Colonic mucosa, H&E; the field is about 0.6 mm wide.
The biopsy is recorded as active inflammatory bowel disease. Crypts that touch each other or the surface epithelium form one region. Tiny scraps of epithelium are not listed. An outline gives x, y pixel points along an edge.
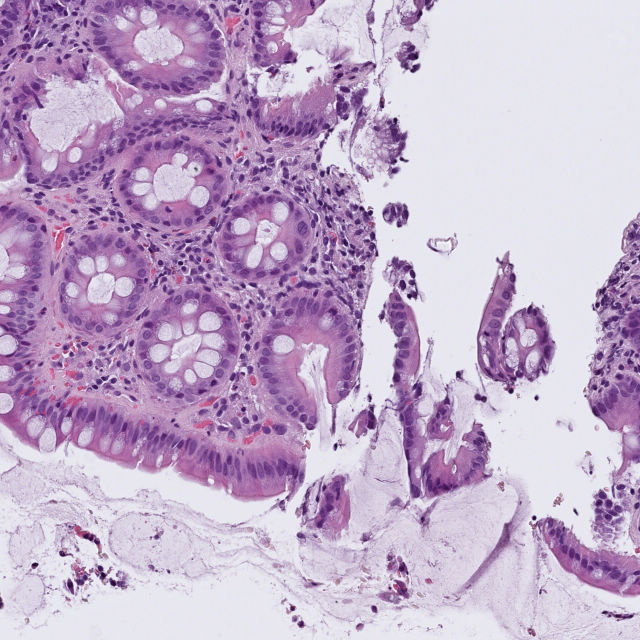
Epithelium makes up about 45% of the tissue, in 20 regions, 8 cut by the border.
Epithelium:
(97, 0) (89, 11) (88, 33) (125, 82) (114, 94) (121, 114) (92, 122) (63, 150) (46, 150) (31, 129) (31, 114) (42, 107) (50, 81) (82, 81) (86, 64) (40, 62) (28, 68) (0, 102) (0, 182) (21, 173) (30, 184) (61, 193) (88, 184) (124, 158) (117, 189) (131, 213) (164, 231) (198, 228) (228, 188) (218, 161) (185, 136) (146, 136) (157, 129) (215, 134) (229, 126) (229, 104) (202, 95) (219, 82) (226, 65) (222, 34) (201, 0); excluding (184, 157) (185, 160) (181, 164) (181, 168) (186, 171) (193, 171) (191, 177) (193, 186) (191, 190) (183, 197) (175, 200) (159, 199) (156, 191) (156, 175) (158, 171) (165, 166) (173, 165) (179, 156); excluding (137, 38) (151, 28) (167, 29) (179, 41) (182, 49) (172, 57) (150, 61) (139, 51)
(26, 0) (0, 0) (0, 56) (14, 43) (27, 9)
(378, 64) (372, 60) (355, 62) (345, 53) (332, 67) (329, 78) (318, 80) (305, 94) (278, 100) (255, 93) (247, 103) (246, 115) (270, 139) (297, 143) (315, 139) (350, 114) (367, 113) (364, 98) (369, 92) (369, 74) (375, 73)
(255, 65) (266, 68) (290, 63) (295, 54) (284, 38) (285, 31) (301, 26) (327, 0) (251, 0) (251, 59)
(375, 116) (372, 121) (374, 151) (379, 161) (393, 166) (403, 154) (407, 144) (406, 136) (400, 130) (396, 117) (389, 118) (385, 115) (378, 119)
(405, 42) (402, 45) (402, 50) (397, 54) (397, 58) (405, 70) (415, 73) (420, 69) (420, 65) (417, 63) (419, 53) (415, 45) (410, 42)
(436, 0) (414, 0) (416, 10) (408, 16) (404, 16) (401, 20) (407, 26) (412, 26) (420, 20) (425, 10) (432, 8)
(0, 193) (0, 241) (8, 240) (7, 273) (0, 280) (0, 421) (35, 448) (51, 432) (55, 448) (71, 444) (152, 473) (171, 467) (243, 501) (296, 493) (306, 464) (278, 442) (231, 447) (163, 416) (76, 396) (46, 377) (47, 313) (91, 337) (112, 336) (139, 312) (151, 269) (124, 236) (94, 233) (67, 253) (51, 293) (45, 222) (30, 206); excluding (101, 274) (110, 274) (113, 277) (115, 283) (111, 297) (106, 303) (92, 302) (89, 299) (89, 285) (94, 277)
(289, 197) (259, 194) (231, 212) (219, 239) (219, 252) (231, 275) (266, 283) (305, 259) (313, 235) (307, 215); excluding (267, 221) (277, 228) (277, 232) (270, 243) (263, 244) (261, 246) (262, 252) (258, 263) (255, 266) (250, 266) (248, 264) (248, 256) (258, 243) (257, 236) (259, 225) (262, 221)
(390, 202) (382, 211) (382, 217) (384, 221) (388, 224) (395, 224) (398, 228) (405, 226) (408, 223) (410, 216) (407, 205) (400, 202)
(206, 290) (180, 289) (158, 304) (136, 343) (149, 391) (173, 412) (218, 393) (238, 357) (237, 325) (224, 302); excluding (199, 335) (201, 340) (198, 348) (180, 361) (176, 371) (168, 372) (166, 370) (166, 365) (172, 360) (174, 345) (187, 337)
(299, 292) (283, 302) (264, 330) (256, 368) (262, 400) (271, 412) (311, 431) (321, 407) (299, 374) (304, 358) (318, 345) (327, 350) (326, 400) (335, 409) (353, 389) (362, 352) (347, 315) (331, 299)
(394, 257) (386, 263) (382, 276) (393, 287) (386, 313) (396, 338) (392, 376) (396, 410) (403, 429) (410, 491) (417, 498) (430, 499) (479, 483) (487, 468) (490, 445) (483, 427) (475, 423) (449, 456) (446, 444) (456, 428) (450, 399) (435, 401) (430, 413) (421, 411) (426, 394) (419, 373) (422, 355) (418, 324) (412, 307) (397, 290) (412, 266)
(511, 265) (495, 279) (477, 336) (481, 369) (489, 378) (506, 383) (545, 374) (556, 350) (539, 309) (530, 306) (506, 317) (516, 293) (517, 276)
(633, 377) (617, 381) (591, 406) (593, 415) (620, 436) (620, 474) (639, 463) (639, 381)
(638, 308) (629, 316) (624, 329) (624, 334) (629, 339) (637, 351) (639, 358) (639, 308)
(340, 476) (336, 477) (327, 488) (317, 515) (311, 522) (316, 529) (329, 537) (339, 534) (348, 525) (352, 514) (346, 483)
(372, 405) (364, 409) (356, 417) (349, 427) (349, 429) (351, 431) (354, 431) (358, 437) (378, 427) (375, 409)
(600, 490) (593, 497) (595, 517) (591, 528) (597, 538) (610, 542) (618, 537) (622, 531) (623, 509) (605, 491)
(535, 522) (544, 542) (566, 572) (591, 587) (624, 598) (639, 596) (638, 558) (611, 549) (590, 548) (563, 521) (553, 517)